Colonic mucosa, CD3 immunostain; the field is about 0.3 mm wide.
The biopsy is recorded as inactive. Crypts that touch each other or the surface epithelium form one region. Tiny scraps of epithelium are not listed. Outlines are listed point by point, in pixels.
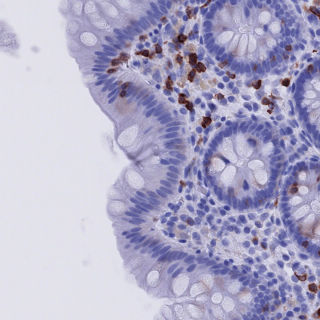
Epithelium:
67,0 62,14 68,49 128,161 106,212 123,263 144,291 164,302 156,319 267,319 274,291 211,252 185,250 155,227 188,158 186,128 126,63 134,42 184,0
259,118 228,124 208,143 203,158 208,190 238,211 257,209 273,197 285,163 281,140
203,17 208,52 240,75 273,72 298,49 305,33 300,17 284,0 215,0
318,59 310,64 300,74 294,83 292,95 298,117 319,149
303,161 285,181 279,211 297,246 319,259 319,162
Epithelium makes up about 60% of the tissue, in 5 regions, 4 cut by the border.